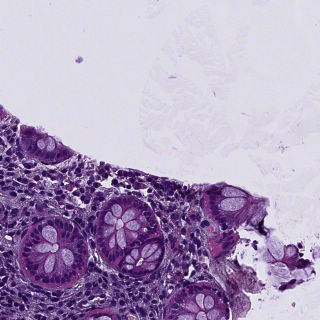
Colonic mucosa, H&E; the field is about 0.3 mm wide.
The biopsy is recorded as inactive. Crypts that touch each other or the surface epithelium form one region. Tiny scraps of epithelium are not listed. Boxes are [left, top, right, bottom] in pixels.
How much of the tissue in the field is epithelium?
About 40%.
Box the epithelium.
[21, 126, 72, 164]
[19, 217, 89, 288]
[93, 195, 167, 280]
[164, 182, 267, 319]
[265, 243, 313, 273]